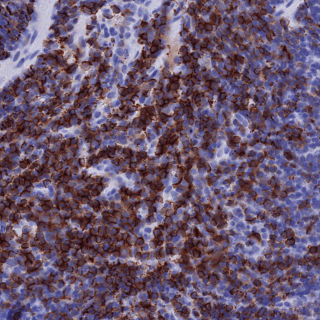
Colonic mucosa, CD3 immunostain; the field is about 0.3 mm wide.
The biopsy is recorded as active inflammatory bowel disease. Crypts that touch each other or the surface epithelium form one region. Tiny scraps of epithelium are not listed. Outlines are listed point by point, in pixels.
There is no epithelium in this field.